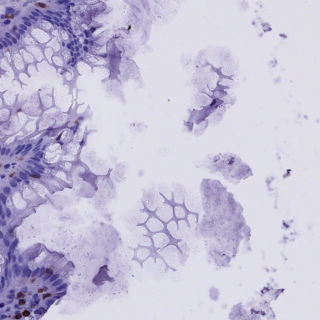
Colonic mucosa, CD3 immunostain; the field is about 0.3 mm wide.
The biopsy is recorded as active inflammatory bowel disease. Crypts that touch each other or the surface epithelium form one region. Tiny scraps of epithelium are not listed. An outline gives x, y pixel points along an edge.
Epithelium:
0,89 0,158 19,162 0,190 0,296 16,285 42,286 45,301 34,315 39,318 70,295 77,269 43,243 24,246 25,231 61,193 99,186 84,156 84,123 91,113 77,104 59,108 50,91 9,99
0,30 0,83 11,77 21,85 46,66 72,92 82,66 105,70 108,81 122,72 124,34 108,25 110,0 41,0
217,220 209,214 201,215 196,210 190,209 185,204 179,203 172,198 165,198 163,203 170,210 168,217 163,218 158,209 147,212 147,218 151,222 159,225 157,229 151,232 152,259 159,259 164,251 177,246 178,240 169,230 172,225 214,225
Epithelium makes up about 50% of the tissue, in 3 regions, 2 cut by the border.